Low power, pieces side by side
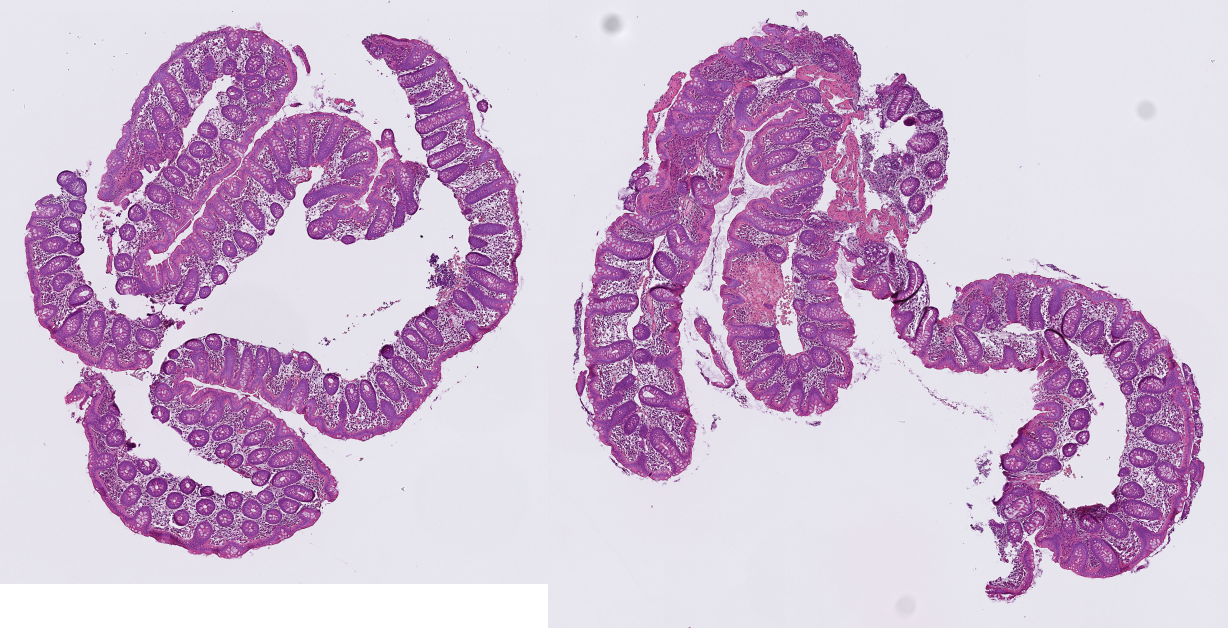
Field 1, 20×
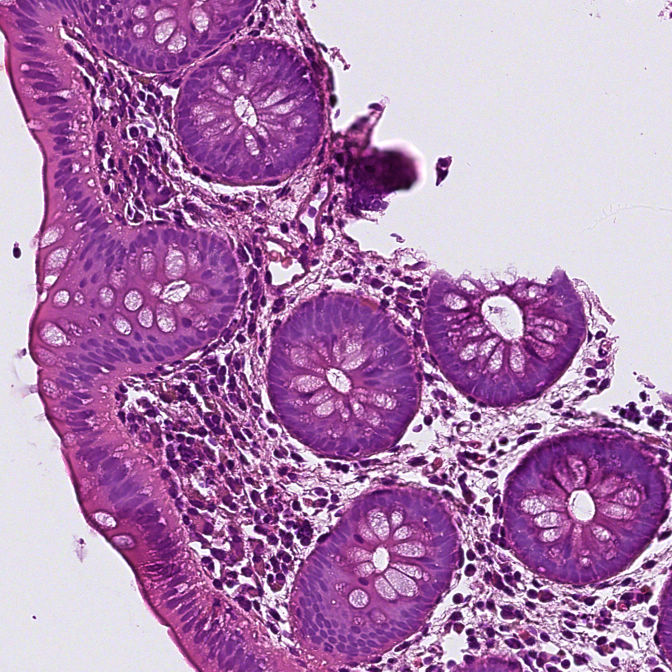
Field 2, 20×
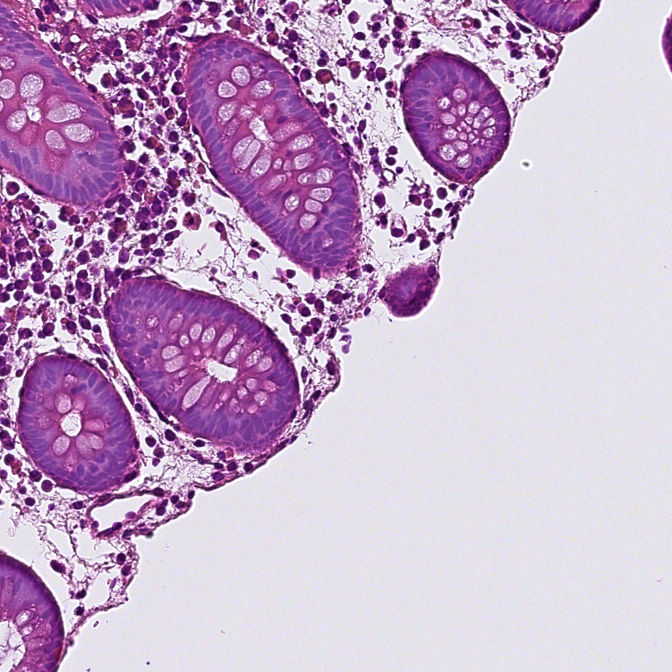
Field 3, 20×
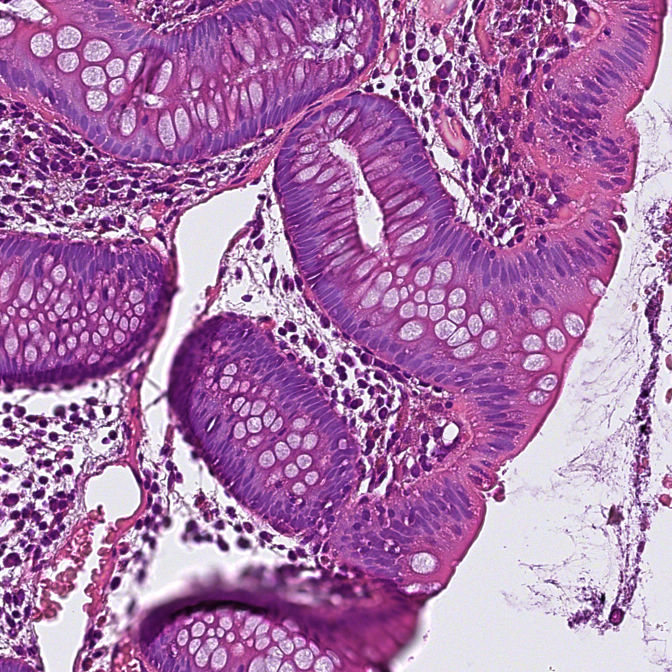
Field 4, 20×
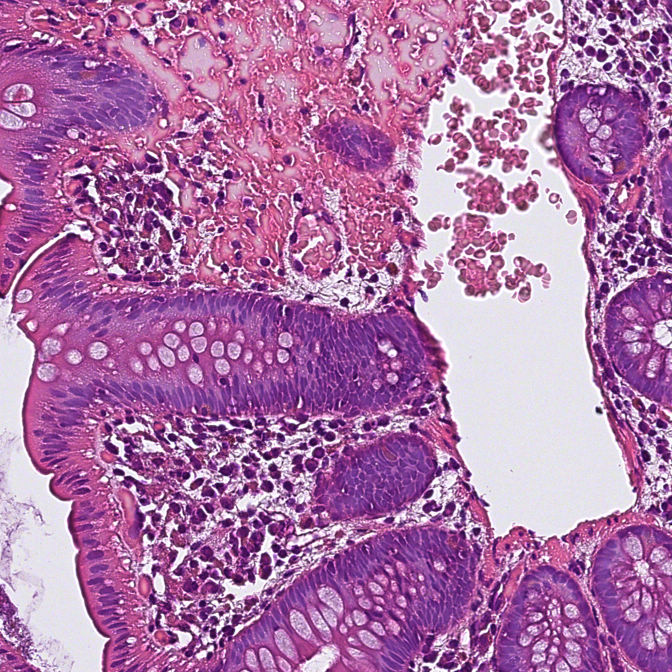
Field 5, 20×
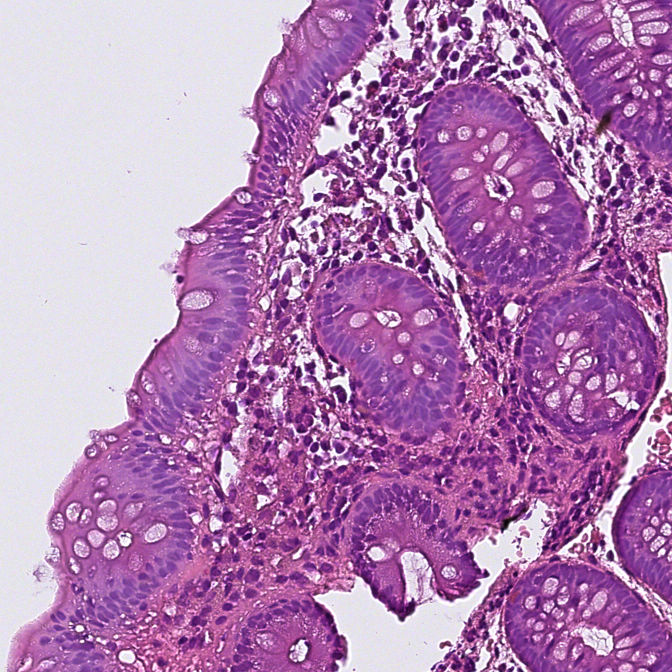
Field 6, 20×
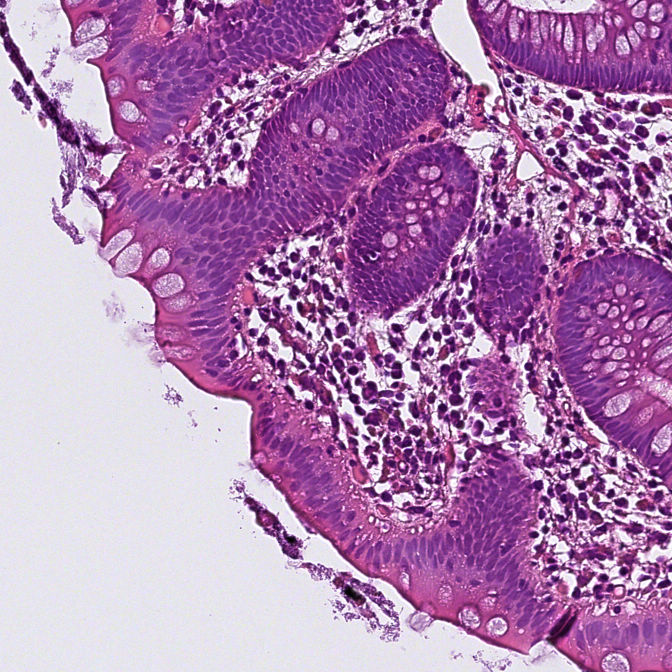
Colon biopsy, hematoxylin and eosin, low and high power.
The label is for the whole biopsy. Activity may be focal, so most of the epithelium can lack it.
No active colitis: no neutrophils within the epithelium.